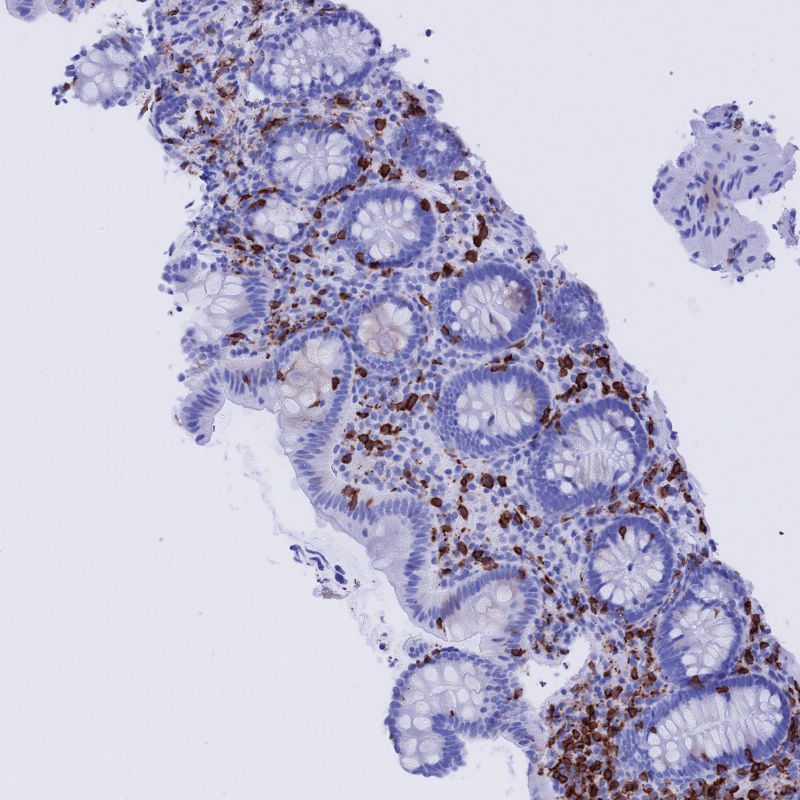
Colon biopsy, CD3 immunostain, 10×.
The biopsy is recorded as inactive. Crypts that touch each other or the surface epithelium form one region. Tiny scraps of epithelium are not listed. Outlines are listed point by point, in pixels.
Epithelium:
(6, 0) (8, 11) (27, 23) (34, 22) (47, 12) (71, 22) (77, 14) (74, 0)
(165, 48) (143, 54) (146, 41) (128, 21) (89, 48) (82, 47) (64, 73) (75, 99) (89, 107) (126, 107) (158, 74)
(155, 110) (156, 137) (169, 146) (204, 147) (220, 137) (226, 127) (219, 105) (201, 94) (170, 96)
(365, 142) (340, 122) (315, 115) (271, 129) (257, 154) (272, 187) (243, 210) (247, 237) (276, 247) (303, 240) (311, 225) (306, 203) (355, 184) (367, 164)
(381, 35) (354, 11) (312, 16) (260, 47) (251, 79) (265, 94) (309, 105) (361, 84) (376, 64)
(405, 116) (392, 132) (391, 155) (423, 181) (445, 182) (457, 177) (471, 155) (462, 137) (424, 111)
(172, 259) (161, 279) (179, 295) (199, 291) (210, 301) (205, 322) (189, 326) (179, 342) (190, 365) (182, 428) (206, 446) (227, 401) (274, 415) (278, 444) (316, 516) (364, 548) (408, 620) (436, 638) (416, 636) (404, 645) (412, 661) (391, 690) (385, 725) (401, 768) (441, 779) (466, 764) (467, 742) (501, 737) (526, 758) (529, 799) (557, 799) (546, 779) (542, 726) (520, 680) (526, 637) (543, 608) (536, 578) (521, 565) (504, 564) (436, 593) (430, 556) (438, 532) (429, 503) (372, 495) (342, 483) (330, 467) (356, 364) (379, 375) (409, 364) (428, 331) (417, 306) (379, 292) (351, 309) (345, 332) (318, 327) (264, 360) (228, 362) (229, 350) (268, 316) (268, 276) (227, 256) (205, 261) (194, 251)
(355, 196) (340, 230) (341, 243) (354, 260) (373, 269) (409, 267) (427, 251) (436, 234) (436, 217) (426, 199) (409, 188) (368, 189)
(516, 268) (487, 262) (445, 285) (434, 312) (447, 340) (468, 352) (494, 353) (516, 345) (536, 319) (537, 299) (528, 277)
(550, 388) (522, 366) (478, 367) (458, 374) (438, 402) (439, 438) (446, 449) (471, 457) (506, 452) (544, 425) (551, 410)
(570, 282) (551, 301) (547, 317) (553, 329) (563, 338) (578, 342) (592, 340) (604, 329) (602, 306) (588, 286)
(628, 404) (614, 398) (586, 403) (548, 430) (531, 474) (546, 511) (570, 513) (609, 503) (638, 477) (647, 437)
(641, 517) (625, 517) (607, 527) (586, 560) (590, 599) (619, 624) (649, 617) (669, 591) (674, 576) (673, 547) (653, 523)
(718, 564) (691, 572) (659, 628) (660, 665) (677, 693) (616, 735) (622, 760) (656, 782) (683, 783) (762, 758) (790, 724) (789, 701) (772, 681) (729, 675) (743, 643) (738, 609) (747, 591) (739, 574)
Epithelium makes up about 50% of the tissue, in 14 regions, 2 cut by the border.